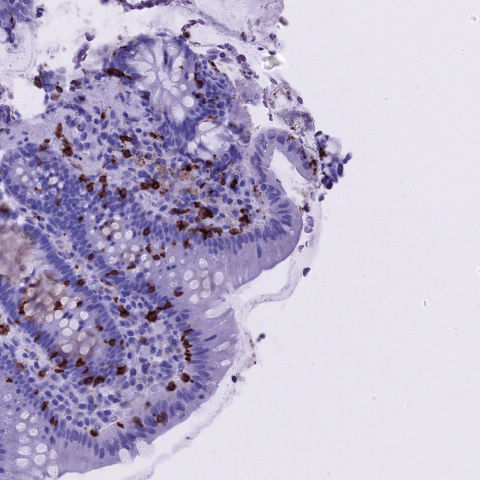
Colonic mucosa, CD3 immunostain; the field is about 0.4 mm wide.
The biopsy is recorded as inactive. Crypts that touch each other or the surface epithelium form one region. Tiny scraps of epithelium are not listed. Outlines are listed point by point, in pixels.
Epithelium:
(0, 0) (0, 30) (11, 35) (22, 26) (27, 26) (31, 23) (34, 0)
(115, 54) (115, 74) (146, 107) (168, 149) (218, 170) (242, 158) (252, 131) (248, 107) (261, 99) (256, 82) (209, 76) (177, 36) (140, 35)
(0, 206) (0, 304) (65, 374) (121, 390) (128, 354) (109, 308) (41, 230)
(280, 129) (259, 134) (250, 165) (264, 220) (231, 232) (156, 215) (124, 189) (94, 183) (40, 145) (26, 144) (1, 159) (0, 179) (18, 203) (45, 215) (104, 281) (148, 299) (181, 334) (187, 369) (167, 392) (141, 403) (111, 429) (85, 432) (57, 416) (0, 341) (0, 479) (56, 479) (132, 461) (214, 396) (239, 353) (239, 324) (228, 297) (284, 261) (303, 228) (302, 213) (272, 166) (274, 155) (281, 154) (308, 182) (322, 176) (321, 160)
Epithelium makes up about 55% of the tissue, in 4 regions, 3 cut by the border.